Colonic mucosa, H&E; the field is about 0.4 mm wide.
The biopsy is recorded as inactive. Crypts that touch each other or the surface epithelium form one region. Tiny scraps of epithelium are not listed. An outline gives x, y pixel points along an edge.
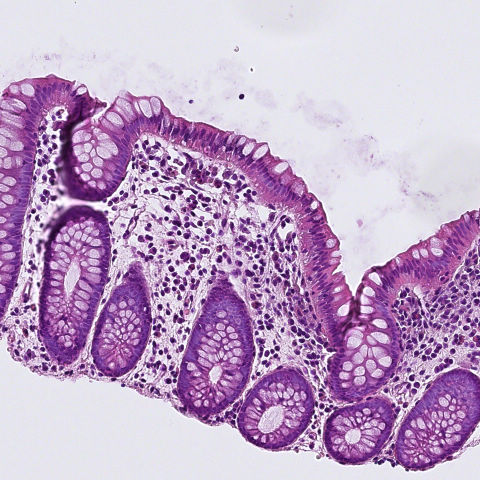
Epithelium:
(3, 92) (0, 325) (22, 267) (24, 223) (35, 181) (40, 123) (53, 109) (66, 113) (60, 135) (62, 180) (72, 197) (88, 202) (103, 201) (119, 188) (137, 141) (142, 137) (161, 138) (235, 165) (255, 186) (262, 201) (284, 208) (295, 217) (304, 272) (331, 343) (328, 386) (344, 404) (328, 418) (323, 442) (330, 455) (344, 465) (362, 465) (382, 452) (396, 415) (391, 402) (375, 394) (394, 374) (402, 351) (393, 303) (403, 289) (431, 288) (449, 280) (479, 236) (479, 209) (445, 224) (386, 264) (373, 267) (353, 293) (338, 269) (340, 242) (321, 202) (292, 167) (264, 143) (175, 115) (155, 96) (128, 93) (107, 105) (83, 86) (54, 75) (17, 81)
(73, 206) (56, 220) (45, 243) (39, 334) (51, 357) (64, 365) (79, 357) (90, 338) (97, 368) (118, 378) (137, 366) (153, 320) (150, 291) (134, 263) (97, 314) (110, 277) (112, 232) (104, 213)
(228, 277) (203, 302) (177, 380) (180, 402) (201, 419) (221, 413) (242, 394) (256, 354) (250, 312)
(295, 368) (277, 369) (262, 378) (238, 412) (241, 434) (261, 449) (276, 452) (288, 447) (313, 417) (316, 399) (311, 383)
(457, 368) (440, 375) (398, 431) (393, 450) (400, 465) (424, 471) (450, 459) (468, 441) (479, 423) (479, 378)
Epithelium makes up about 55% of the tissue, in 5 regions, 2 cut by the border.